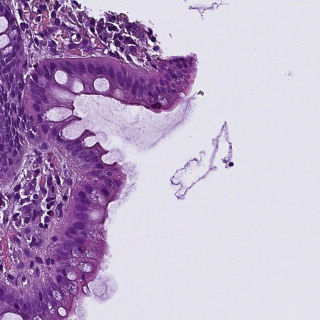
Colon biopsy, H&E, 10×.
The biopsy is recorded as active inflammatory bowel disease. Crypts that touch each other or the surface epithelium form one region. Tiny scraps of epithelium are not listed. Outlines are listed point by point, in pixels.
Epithelium:
(0, 0) (0, 182) (16, 176) (30, 145) (55, 147) (76, 174) (52, 270) (23, 287) (0, 280) (0, 319) (69, 319) (78, 302) (92, 294) (90, 284) (109, 246) (110, 205) (126, 180) (117, 162) (107, 160) (108, 151) (90, 142) (93, 131) (68, 135) (81, 119) (76, 99) (105, 97) (165, 112) (189, 92) (198, 66) (190, 55) (161, 59) (148, 68) (106, 57) (51, 58) (26, 80) (23, 35) (12, 10)
Epithelium makes up about 50% of the tissue, in 1 region, 1 cut by the border.